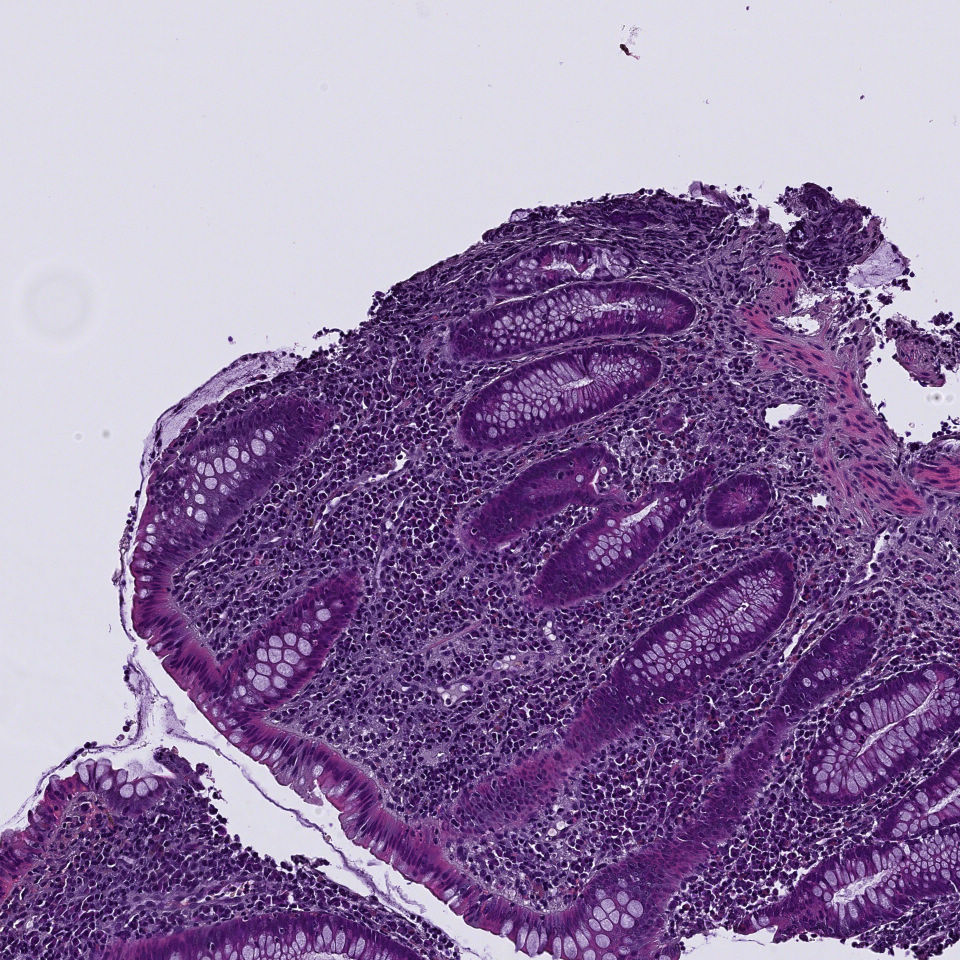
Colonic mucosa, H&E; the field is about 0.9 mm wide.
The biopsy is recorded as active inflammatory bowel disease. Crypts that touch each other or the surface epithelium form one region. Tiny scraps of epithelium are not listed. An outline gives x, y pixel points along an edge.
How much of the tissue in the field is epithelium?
About 35%.
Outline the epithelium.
697,311 678,291 623,281 636,260 618,245 554,243 498,268 492,287 514,300 463,321 450,344 460,357 494,361 591,338 668,336 686,329
659,360 627,344 575,348 530,362 470,401 460,436 489,451 586,421 646,391 660,374
203,405 149,470 130,563 133,627 198,710 282,786 302,796 320,792 338,811 341,827 354,844 423,885 469,926 508,939 527,956 680,959 681,942 661,939 668,900 682,877 732,833 763,785 785,733 866,669 878,637 873,624 862,617 848,619 803,658 758,737 723,771 694,822 650,850 599,872 572,907 535,912 498,897 445,857 434,830 417,831 384,807 377,786 363,771 324,744 274,728 265,720 269,710 290,699 314,675 350,621 359,595 355,580 339,578 309,590 221,665 172,605 173,572 216,540 292,468 326,426 321,407 286,397 184,447 189,432 219,406
707,475 697,472 683,480 654,483 634,499 618,489 616,457 603,447 582,446 525,471 474,515 463,537 478,548 492,548 567,506 596,506 595,517 548,561 536,581 533,601 562,607 599,595 634,572 695,506
766,481 756,475 736,475 716,488 706,504 709,524 717,529 729,529 757,520 771,500
789,557 773,550 742,564 656,624 590,696 561,745 465,791 441,827 444,836 462,847 528,820 574,764 757,649 792,606 796,574
210,767 204,762 193,767 174,751 161,748 153,758 172,773 173,778 149,772 132,777 128,771 114,768 111,760 98,759 79,763 72,775 54,779 28,815 26,826 6,831 0,838 0,905 17,879 42,855 48,838 77,795 94,794 112,811 131,817 148,810 169,793 182,789 204,791 203,777
959,750 888,812 874,842 825,859 737,931 844,939 897,919 923,898 959,891
959,672 934,663 849,703 808,756 803,777 809,796 824,805 853,806 923,760 959,728
422,959 385,934 344,917 296,911 116,945 110,959